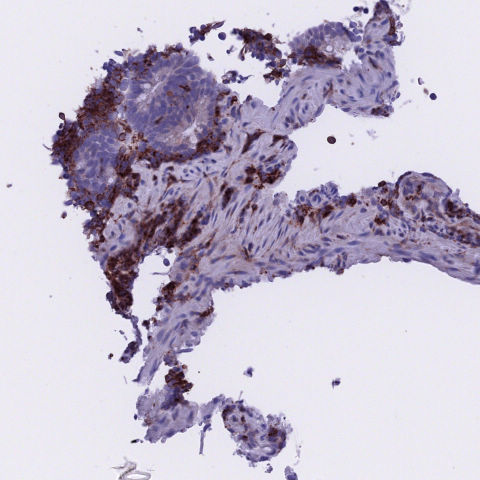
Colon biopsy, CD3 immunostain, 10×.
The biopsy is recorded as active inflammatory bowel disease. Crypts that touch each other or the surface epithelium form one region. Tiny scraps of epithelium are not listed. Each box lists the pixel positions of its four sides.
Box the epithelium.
left=125, top=51, right=220, bottom=153
left=287, top=22, right=358, bottom=64
left=72, top=133, right=124, bottom=191
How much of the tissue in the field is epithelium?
About 10%.